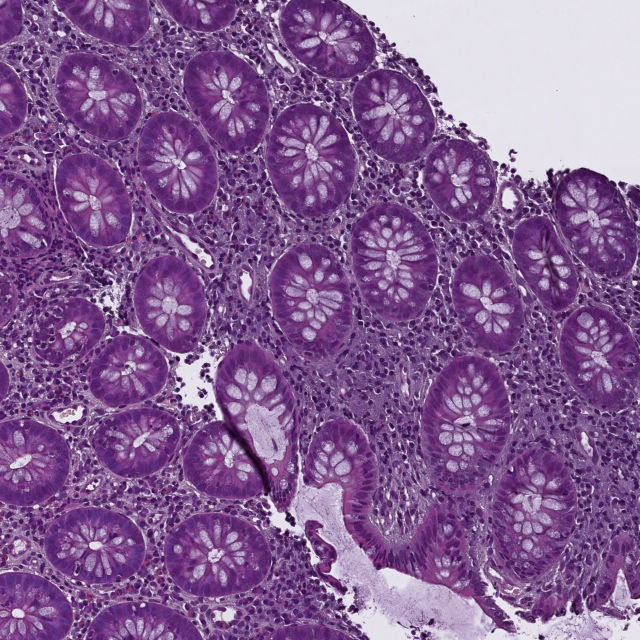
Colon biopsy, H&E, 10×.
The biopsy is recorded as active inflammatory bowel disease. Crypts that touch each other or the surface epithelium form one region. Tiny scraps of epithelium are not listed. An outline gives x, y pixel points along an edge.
Epithelium:
(0, 62) (0, 137) (21, 126) (27, 113) (28, 100) (14, 72)
(21, 0) (0, 0) (0, 45) (12, 40) (22, 30) (24, 17)
(69, 56) (56, 78) (56, 97) (65, 114) (100, 139) (118, 140) (128, 135) (144, 107) (133, 80) (104, 58) (90, 54)
(56, 0) (83, 31) (121, 46) (138, 42) (151, 21) (147, 0)
(161, 113) (142, 132) (138, 151) (142, 176) (169, 209) (185, 214) (197, 212) (211, 201) (218, 184) (214, 153) (190, 121) (179, 114)
(159, 0) (179, 23) (202, 32) (226, 25) (236, 9) (235, 0)
(203, 53) (188, 65) (184, 76) (191, 107) (222, 146) (235, 153) (249, 150) (259, 143) (270, 114) (265, 85) (256, 71) (238, 57) (223, 52)
(302, 104) (287, 110) (276, 121) (266, 161) (285, 204) (298, 214) (318, 218) (345, 201) (358, 164) (348, 136) (334, 116) (317, 106)
(283, 11) (280, 30) (285, 43) (300, 61) (319, 74) (345, 80) (365, 70) (374, 60) (376, 45) (359, 15) (345, 4) (294, 0)
(373, 72) (356, 87) (355, 117) (374, 151) (392, 162) (410, 162) (422, 155) (432, 141) (436, 121) (419, 89) (399, 72)
(0, 172) (0, 252) (9, 257) (37, 257) (52, 243) (52, 216) (30, 182) (17, 174)
(67, 158) (56, 175) (56, 188) (69, 223) (92, 245) (108, 247) (122, 242) (130, 230) (133, 212) (119, 175) (110, 165) (89, 154)
(305, 243) (278, 263) (270, 287) (273, 310) (288, 339) (303, 356) (319, 362) (343, 347) (353, 323) (353, 299) (334, 254) (316, 243)
(384, 203) (355, 225) (350, 254) (366, 302) (386, 319) (401, 322) (422, 312) (438, 272) (438, 255) (411, 211)
(431, 152) (424, 168) (424, 181) (430, 195) (452, 218) (464, 222) (481, 219) (495, 199) (498, 180) (494, 164) (470, 141) (448, 139)
(535, 217) (526, 220) (515, 232) (513, 255) (525, 282) (548, 308) (561, 310) (573, 302) (579, 289) (579, 275) (550, 223)
(577, 169) (556, 189) (556, 219) (569, 245) (590, 270) (612, 279) (624, 276) (638, 253) (626, 203) (605, 176)
(0, 274) (0, 325) (11, 316) (16, 306) (15, 297) (7, 280)
(96, 306) (72, 299) (62, 300) (47, 310) (31, 338) (35, 353) (56, 365) (67, 365) (86, 355) (100, 341) (106, 327)
(142, 336) (114, 339) (92, 364) (90, 390) (104, 404) (117, 407) (138, 403) (163, 387) (169, 373) (167, 363)
(160, 257) (143, 269) (135, 307) (144, 330) (165, 348) (182, 354) (197, 346) (207, 320) (206, 300) (186, 263)
(225, 357) (214, 386) (223, 419) (206, 426) (184, 458) (185, 474) (199, 491) (231, 500) (267, 497) (284, 510) (300, 477) (311, 488) (337, 488) (345, 530) (375, 567) (446, 587) (477, 605) (498, 629) (515, 632) (471, 563) (455, 510) (433, 502) (412, 534) (385, 536) (372, 520) (378, 472) (363, 434) (337, 417) (314, 438) (301, 468) (302, 421) (280, 368) (257, 346); excluding (253, 408) (271, 413) (275, 417) (280, 431) (279, 438) (273, 436) (270, 438) (272, 453) (270, 460) (261, 456) (255, 449) (255, 442) (249, 428) (249, 415)
(477, 356) (454, 361) (440, 374) (422, 414) (426, 470) (441, 488) (458, 494) (474, 490) (487, 479) (503, 453) (512, 424) (509, 397) (491, 363)
(479, 256) (458, 269) (453, 282) (454, 306) (459, 322) (475, 343) (501, 354) (520, 337) (525, 313) (505, 269) (488, 256)
(582, 308) (563, 329) (562, 365) (589, 403) (607, 410) (625, 407) (632, 402) (639, 383) (639, 349) (626, 326) (600, 306)
(15, 419) (0, 424) (0, 499) (31, 506) (64, 487) (71, 454) (65, 440) (51, 428) (31, 419)
(51, 525) (45, 539) (46, 556) (71, 578) (105, 586) (126, 579) (142, 564) (142, 534) (120, 513) (84, 507)
(166, 411) (142, 407) (107, 419) (94, 437) (100, 461) (123, 477) (138, 478) (161, 469) (174, 456) (181, 434)
(542, 448) (506, 463) (491, 505) (491, 533) (500, 565) (523, 584) (536, 581) (556, 566) (578, 510) (570, 472) (559, 457)
(1, 575) (0, 639) (62, 639) (69, 632) (73, 621) (70, 604) (54, 585) (27, 572)
(87, 639) (202, 638) (185, 617) (165, 606) (129, 602) (106, 609) (93, 623)
(167, 538) (170, 574) (185, 592) (202, 598) (248, 590) (266, 577) (272, 560) (256, 528) (216, 512) (193, 516)
(272, 639) (354, 639) (342, 632) (321, 625) (301, 625) (283, 628) (279, 630)
(311, 520) (306, 525) (306, 533) (311, 541) (313, 550) (319, 558) (319, 561) (314, 568) (314, 572) (322, 582) (329, 584) (342, 594) (345, 594) (347, 592) (346, 587) (339, 579) (331, 574) (332, 566) (336, 560) (336, 551) (332, 545) (320, 536) (320, 530) (322, 528) (321, 524) (315, 520)
(557, 591) (548, 591) (537, 600) (533, 607) (533, 614) (536, 617) (547, 622) (566, 614) (568, 606) (561, 594)
(637, 539) (622, 536) (611, 544) (603, 560) (601, 578) (593, 595) (587, 601) (589, 607) (597, 609) (611, 598) (619, 581) (626, 582) (633, 592) (639, 589) (639, 541)
Epithelium makes up about 50% of the tissue, in 36 regions, 14 cut by the border.